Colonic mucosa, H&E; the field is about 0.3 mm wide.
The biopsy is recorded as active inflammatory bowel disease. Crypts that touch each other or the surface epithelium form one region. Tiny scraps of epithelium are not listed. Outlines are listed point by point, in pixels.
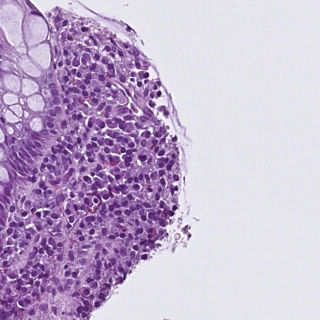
Epithelium makes up about 20% of the tissue, in 1 region, 1 cut by the border.
Epithelium:
(30, 0) (0, 0) (0, 259) (12, 202) (58, 136) (63, 115) (61, 34)